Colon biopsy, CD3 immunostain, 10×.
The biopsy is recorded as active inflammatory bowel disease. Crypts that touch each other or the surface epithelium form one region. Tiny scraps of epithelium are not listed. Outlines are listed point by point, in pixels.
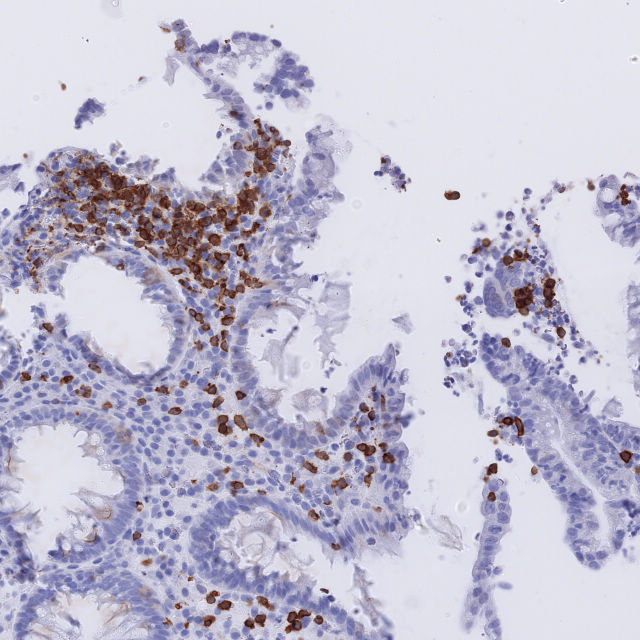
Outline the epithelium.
105,106 94,98 88,99 77,111 74,119 75,129 80,130 84,123 91,124 95,118 104,116 106,113
309,67 302,64 296,54 286,49 279,39 264,33 239,30 227,38 222,39 220,36 199,44 190,31 179,31 177,49 184,56 186,65 206,88 204,97 219,102 221,105 217,112 234,125 225,130 229,142 222,146 209,168 199,178 199,189 183,184 173,166 156,173 159,158 152,158 146,154 141,154 135,161 128,162 123,167 124,172 148,182 157,189 170,186 181,190 190,198 209,201 217,199 222,191 240,182 249,173 252,166 252,138 257,133 251,108 242,94 223,77 237,76 238,67 248,58 250,68 255,69 264,58 276,52 273,73 261,85 261,89 302,109 308,101 306,94 311,93 315,87
317,124 305,135 308,150 301,162 300,177 285,199 275,225 266,234 268,244 259,265 261,278 232,328 230,370 236,381 234,397 248,428 289,454 307,453 337,441 368,396 378,396 382,439 380,472 375,480 381,501 353,512 343,521 323,525 263,492 228,497 197,519 189,532 187,550 200,577 213,587 247,593 322,618 349,639 395,639 394,624 382,613 372,615 367,627 328,589 319,587 317,594 314,591 317,580 304,570 314,559 311,556 304,561 295,545 302,535 317,542 331,563 341,559 348,564 359,561 367,553 394,556 414,526 422,525 421,513 405,504 412,471 410,450 401,438 415,419 415,415 405,409 410,399 401,388 410,382 409,369 397,366 399,350 390,344 382,354 371,357 350,375 333,402 312,387 295,394 291,405 295,421 292,422 279,413 283,390 261,384 261,372 253,363 256,356 248,345 251,329 265,327 268,333 274,332 279,311 288,311 301,321 315,305 312,296 304,297 299,291 310,291 321,277 318,273 297,271 304,263 293,259 294,247 299,244 301,250 311,249 319,240 319,224 332,211 330,205 345,199 334,183 341,159 333,138 336,132 332,127
62,255 45,273 46,288 50,293 64,298 65,288 61,281 68,269 74,263 78,263 81,257 95,257 107,266 122,272 127,278 136,279 142,287 140,299 142,301 149,299 151,304 159,306 160,319 168,332 169,340 166,357 160,366 156,368 152,363 144,362 143,370 134,373 122,364 119,358 108,356 89,332 83,330 72,333 69,316 64,312 58,313 54,318 54,327 58,336 92,371 126,387 148,386 163,379 182,357 190,332 185,304 173,282 141,254 117,251 105,242 91,247 75,248
610,175 599,185 596,211 604,221 603,231 612,242 621,247 638,247 636,262 639,263 639,205 627,186
0,325 0,346 6,347 5,349 0,348 0,396 14,379 23,361 21,346
298,324 291,328 284,339 271,339 264,349 262,360 269,363 271,373 273,375 277,374 280,382 284,382 287,378 297,378 300,373 300,359 297,356 290,355 286,351 287,346 296,338 300,330
486,333 479,357 505,390 525,453 563,508 564,540 580,563 599,570 639,517 639,427 618,418 614,398 593,414 592,404 533,352
489,279 482,288 482,302 485,311 493,319 503,319 507,316 505,299 496,283
639,282 631,283 626,289 627,325 634,334 628,342 628,356 636,359 636,367 632,370 632,386 639,398
87,407 52,404 30,407 13,416 0,429 0,527 18,565 34,574 40,568 31,549 31,534 39,530 43,522 38,510 27,503 21,505 14,496 21,491 15,483 23,463 17,451 28,430 42,431 48,426 55,431 59,426 68,425 76,434 84,432 86,436 79,446 83,458 95,459 97,466 110,471 112,478 122,486 116,494 82,487 76,496 83,507 71,512 75,521 67,531 56,536 54,547 47,553 49,559 62,565 83,565 98,559 117,543 142,506 142,459 132,435 124,426
486,475 482,479 479,512 483,523 460,621 466,633 479,626 486,639 502,639 503,629 493,592 497,587 495,578 503,572 503,567 495,560 502,550 501,540 511,531 512,507 508,482
174,638 153,590 134,573 111,564 45,576 21,609 14,628 14,639 79,639 81,623 63,604 75,597 93,596 99,605 115,608 104,624 108,634 121,630 120,639
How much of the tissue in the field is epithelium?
About 45%.